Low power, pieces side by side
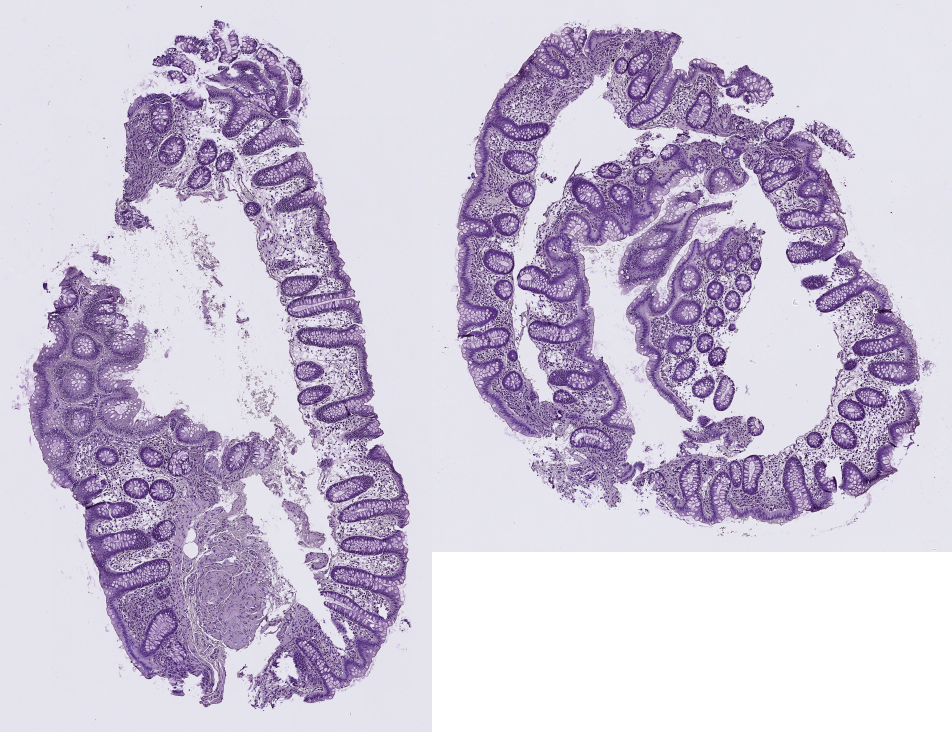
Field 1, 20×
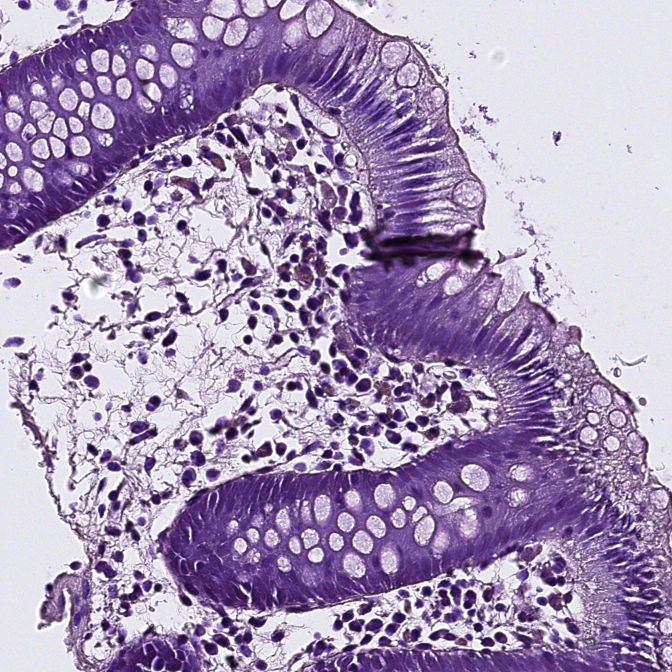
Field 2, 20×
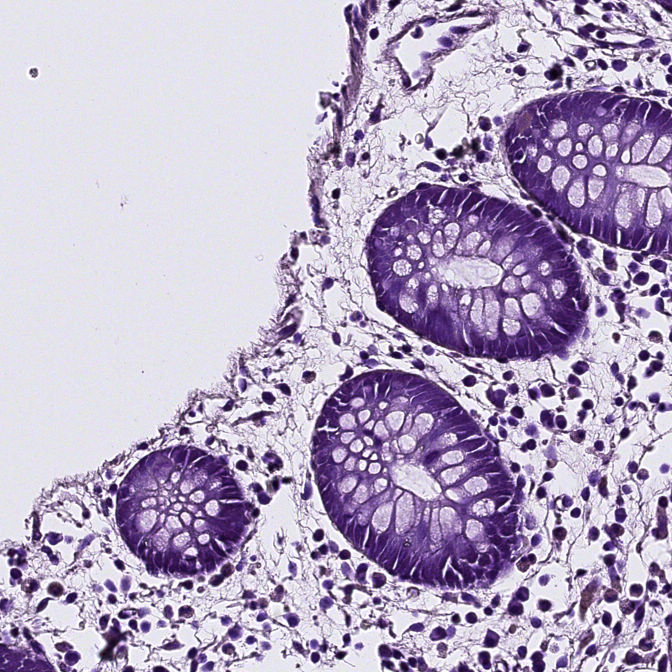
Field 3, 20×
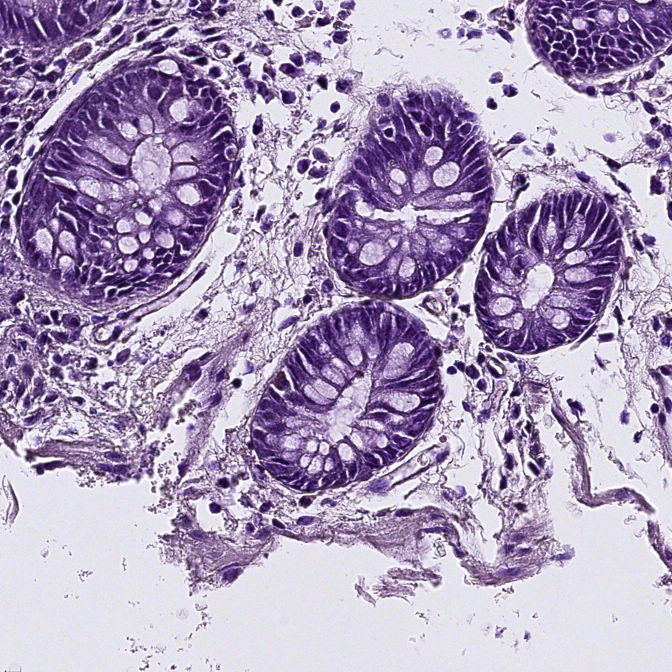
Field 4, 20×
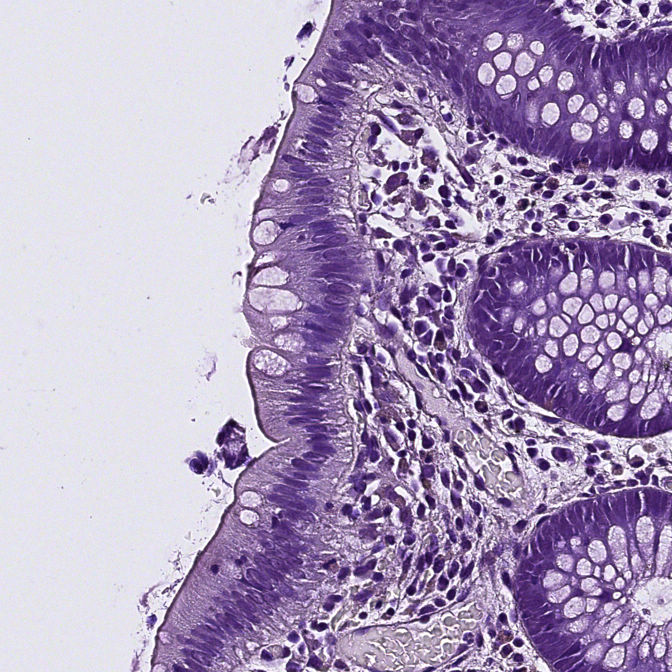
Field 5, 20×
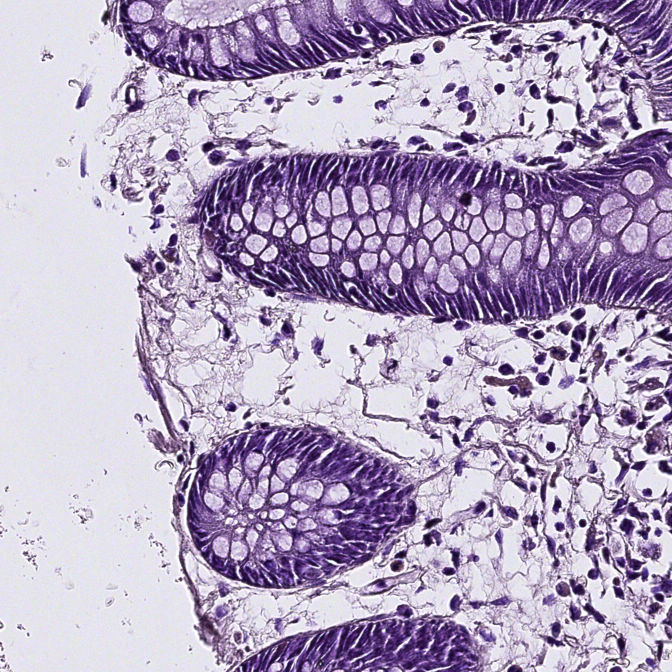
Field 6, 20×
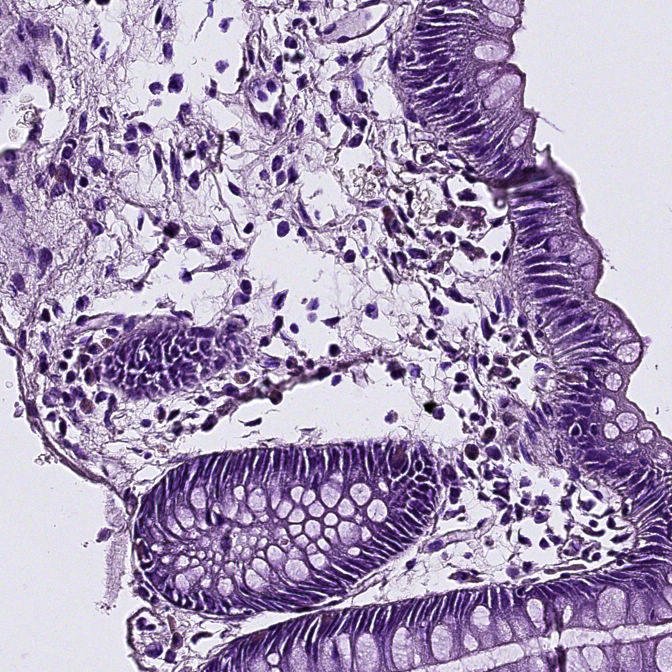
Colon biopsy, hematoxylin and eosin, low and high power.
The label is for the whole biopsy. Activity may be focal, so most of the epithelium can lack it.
Colonic mucosa without active inflammation.